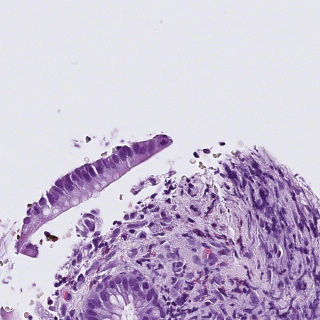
Colon biopsy, H&E, 10×.
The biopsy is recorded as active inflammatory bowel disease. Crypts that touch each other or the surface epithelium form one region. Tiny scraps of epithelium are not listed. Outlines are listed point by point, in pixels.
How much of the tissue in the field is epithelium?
About 15%.
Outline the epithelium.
171,137 169,135 156,135 144,141 135,141 126,146 120,146 110,155 84,164 61,177 28,212 20,236 16,241 16,252 30,258 36,258 39,254 39,246 31,241 31,236 44,224 88,200 134,167 167,148 171,144
82,319 122,319 128,316 128,306 132,319 167,319 156,289 139,273 104,279 87,297